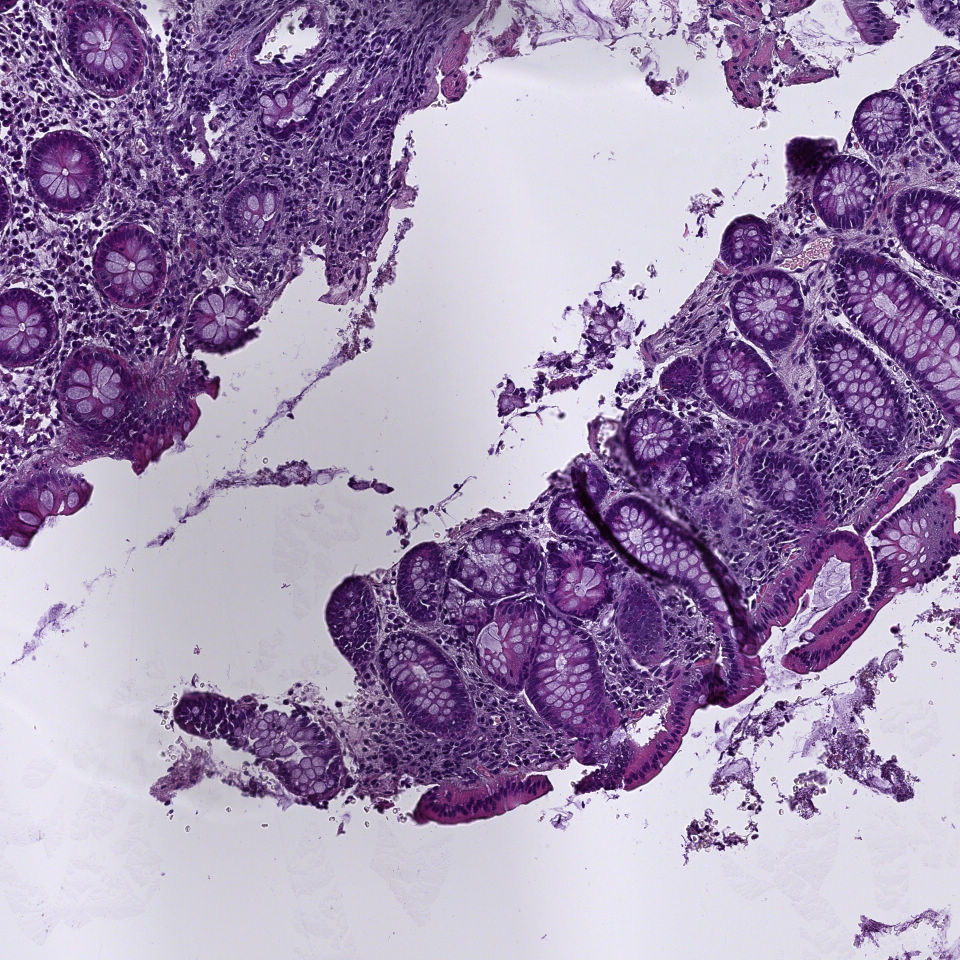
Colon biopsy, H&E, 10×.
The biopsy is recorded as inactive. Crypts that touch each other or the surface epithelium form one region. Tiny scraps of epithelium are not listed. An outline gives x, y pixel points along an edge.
Epithelium makes up about 35% of the tissue, in 28 regions, 7 cut by the border.
Epithelium:
(75, 0) (64, 30) (68, 64) (90, 90) (107, 98) (122, 94) (143, 70) (142, 37) (117, 7) (103, 0)
(351, 67) (341, 58) (334, 58) (287, 86) (281, 84) (276, 74) (255, 75) (248, 82) (241, 102) (263, 132) (277, 140) (287, 140) (312, 125) (319, 104) (343, 86) (351, 75)
(393, 76) (382, 78) (356, 104) (345, 121) (345, 141) (353, 141) (364, 133) (384, 109) (395, 83)
(842, 0) (845, 11) (863, 42) (877, 48) (893, 39) (897, 28) (880, 6) (885, 0)
(894, 90) (882, 90) (868, 96) (858, 106) (853, 117) (853, 130) (866, 150) (879, 157) (894, 153) (903, 143) (912, 125) (911, 111) (905, 98)
(948, 83) (933, 98) (929, 106) (929, 113) (936, 137) (959, 165) (959, 80)
(62, 130) (33, 146) (26, 174) (43, 202) (69, 213) (93, 203) (103, 186) (104, 167) (95, 147) (83, 136)
(116, 228) (101, 242) (94, 262) (94, 277) (101, 290) (116, 304) (137, 309) (151, 303) (162, 289) (167, 262) (151, 233) (137, 225)
(276, 185) (248, 181) (227, 199) (222, 217) (237, 243) (244, 246) (261, 243) (281, 221) (285, 199)
(895, 263) (841, 251) (835, 296) (955, 431) (949, 455) (904, 506) (933, 457) (899, 469) (852, 532) (804, 538) (752, 609) (709, 548) (648, 502) (624, 497) (602, 517) (609, 483) (591, 462) (552, 503) (549, 523) (565, 538) (546, 551) (507, 523) (479, 531) (455, 557) (424, 542) (402, 559) (396, 590) (409, 617) (441, 621) (471, 640) (488, 679) (525, 691) (545, 722) (575, 739) (577, 759) (595, 768) (577, 793) (645, 785) (675, 756) (698, 710) (753, 694) (766, 677) (759, 652) (772, 629) (791, 621) (832, 561) (846, 566) (850, 591) (783, 657) (801, 675) (831, 666) (884, 607) (959, 554) (950, 490) (959, 484) (959, 321); excluding (605, 545) (641, 573) (682, 589) (722, 645) (719, 662) (688, 667) (675, 681) (661, 729) (644, 746) (627, 735) (608, 701) (589, 622) (608, 610) (619, 572)
(754, 215) (737, 218) (726, 229) (721, 242) (721, 255) (728, 265) (745, 268) (762, 261) (773, 251) (771, 227)
(832, 156) (813, 180) (812, 202) (825, 224) (839, 231) (852, 231) (869, 222) (876, 212) (881, 180) (860, 158)
(902, 193) (893, 211) (893, 227) (902, 245) (931, 271) (959, 282) (959, 199) (925, 188)
(220, 379) (210, 379) (201, 360) (175, 356) (153, 383) (141, 387) (106, 348) (88, 346) (74, 354) (56, 383) (67, 439) (54, 454) (24, 466) (0, 491) (0, 537) (21, 546) (49, 517) (82, 509) (93, 490) (70, 468) (110, 458) (129, 461) (141, 474) (186, 439) (199, 420) (198, 396) (215, 399)
(28, 289) (11, 289) (0, 295) (0, 363) (10, 368) (27, 366) (42, 357) (57, 330) (52, 306)
(211, 288) (194, 302) (186, 319) (185, 336) (199, 350) (223, 355) (243, 347) (255, 336) (261, 312) (252, 299) (235, 289)
(611, 308) (604, 312) (595, 312) (587, 330) (588, 345) (601, 353) (608, 350) (613, 337) (615, 313)
(688, 356) (677, 359) (660, 377) (661, 386) (675, 397) (688, 390) (696, 380) (699, 371) (698, 364)
(715, 342) (704, 362) (703, 383) (719, 408) (743, 422) (777, 423) (793, 436) (802, 434) (807, 426) (784, 382) (769, 365) (738, 340)
(764, 268) (745, 276) (733, 288) (729, 306) (744, 337) (768, 352) (780, 352) (800, 333) (805, 302) (795, 278)
(818, 333) (810, 341) (811, 354) (836, 408) (862, 446) (883, 459) (894, 457) (908, 424) (908, 408) (899, 388) (860, 340) (839, 331)
(633, 415) (623, 428) (622, 446) (635, 469) (656, 472) (683, 464) (688, 471) (688, 490) (700, 498) (710, 495) (725, 479) (732, 461) (726, 435) (692, 436) (680, 419) (658, 408)
(759, 450) (752, 457) (747, 473) (748, 489) (754, 499) (798, 527) (818, 525) (827, 506) (822, 488) (810, 467) (789, 453)
(352, 576) (333, 592) (326, 622) (334, 642) (352, 663) (361, 665) (373, 650) (379, 614) (368, 583)
(388, 636) (380, 648) (377, 667) (406, 721) (447, 739) (468, 734) (476, 720) (475, 709) (452, 659) (420, 634) (401, 631)
(633, 580) (627, 584) (619, 605) (618, 630) (633, 657) (647, 667) (661, 660) (664, 625) (653, 594) (645, 585)
(174, 711) (179, 727) (193, 736) (251, 740) (287, 790) (312, 804) (334, 797) (348, 778) (335, 732) (313, 721) (301, 708) (288, 714) (195, 692) (185, 696)
(553, 786) (545, 775) (502, 774) (470, 790) (435, 788) (422, 796) (415, 816) (424, 823) (448, 826) (485, 820) (539, 799)